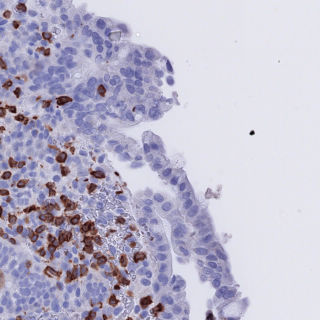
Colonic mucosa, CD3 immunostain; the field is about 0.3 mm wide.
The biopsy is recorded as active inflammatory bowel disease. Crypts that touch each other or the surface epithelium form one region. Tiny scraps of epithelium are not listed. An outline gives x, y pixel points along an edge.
Epithelium:
0,51 0,100 16,102 26,91 26,83
49,0 64,38 54,58 33,66 31,88 59,106 76,132 95,148 110,153 130,170 147,166 169,189 165,192 147,187 133,200 153,269 152,319 190,319 187,281 174,271 174,262 192,263 199,281 214,290 205,319 241,319 250,301 239,289 209,206 185,169 168,155 160,135 148,129 139,138 127,133 142,123 160,120 172,109 162,89 166,81 163,55 149,45 134,43 133,32 124,22 89,11 84,3 75,5 74,0
0,237 0,317 71,311 111,298 113,286 104,277 91,274 72,284 55,284 25,249
Epithelium makes up about 50% of the tissue, in 3 regions, 3 cut by the border.